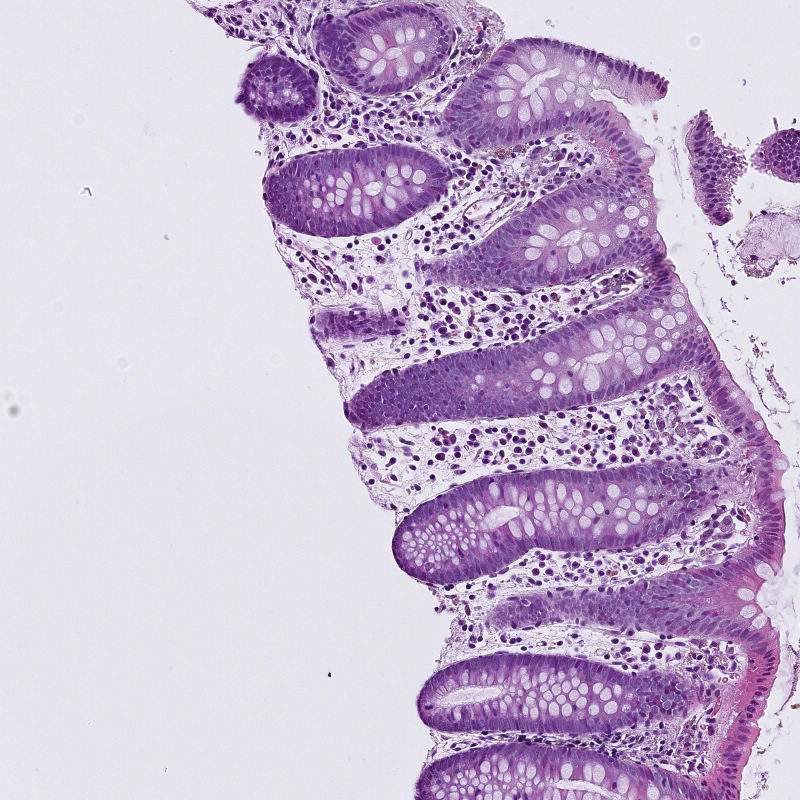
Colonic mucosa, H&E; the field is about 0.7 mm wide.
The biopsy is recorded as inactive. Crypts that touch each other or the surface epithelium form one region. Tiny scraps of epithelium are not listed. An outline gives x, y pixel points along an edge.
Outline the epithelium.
249,66 238,102 250,116 288,124 304,119 317,108 318,86 296,62 266,55
451,20 428,4 399,1 350,18 318,20 314,38 344,84 384,97 410,90 446,60 457,37
511,40 448,104 439,136 471,153 578,134 604,162 517,213 483,242 426,262 421,270 432,283 463,289 551,287 622,267 636,269 643,282 636,293 525,343 469,349 387,370 353,397 345,414 364,430 521,419 609,402 673,374 695,377 743,450 746,472 755,478 757,518 746,546 719,564 682,568 605,593 558,587 513,596 500,603 488,621 501,631 579,624 737,645 746,665 731,694 732,722 717,746 713,768 701,779 588,748 526,741 479,747 435,761 421,774 417,796 740,799 742,772 760,735 758,720 765,713 781,656 780,636 759,604 759,594 767,582 761,570 775,574 783,564 782,477 788,460 722,360 667,257 649,173 655,160 652,148 612,103 591,95 594,86 649,103 666,96 669,82 627,60 551,37
700,113 690,121 686,135 690,173 699,205 710,221 722,226 732,218 732,185 740,175 743,162 715,134 707,115
448,173 434,156 402,144 336,150 273,173 264,199 271,215 298,233 359,237 400,225 440,200
782,130 762,143 755,153 754,165 779,179 799,183 799,130
315,335 326,342 354,341 375,336 394,338 404,332 410,319 396,308 389,312 382,308 370,310 365,307 352,310 330,309 319,315
714,498 700,475 663,460 495,473 422,504 395,531 392,552 417,580 470,582 534,549 584,553 658,542 694,523
416,706 426,725 445,734 582,736 683,719 713,695 671,672 625,673 566,654 498,652 436,672; excluding 445,703 446,697 451,693 466,688 499,688 501,690 498,696 482,701 464,702 454,705
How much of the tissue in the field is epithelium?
About 55%.